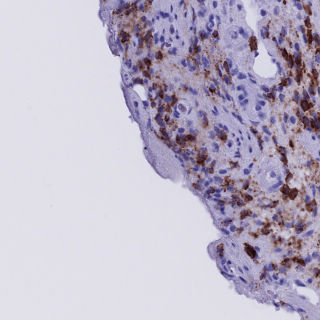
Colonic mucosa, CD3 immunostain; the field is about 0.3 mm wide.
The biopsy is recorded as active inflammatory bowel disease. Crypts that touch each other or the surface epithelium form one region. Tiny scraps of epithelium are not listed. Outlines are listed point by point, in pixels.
There is no epithelium in this field.